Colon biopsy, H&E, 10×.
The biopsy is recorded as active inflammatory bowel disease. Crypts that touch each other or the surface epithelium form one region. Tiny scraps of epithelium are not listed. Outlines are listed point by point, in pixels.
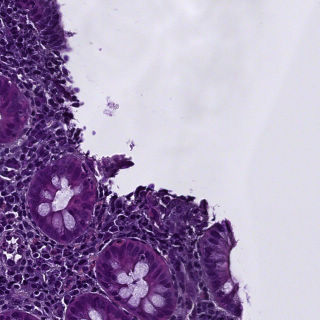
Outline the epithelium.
(0, 77) (1, 146) (12, 143) (19, 138) (28, 119) (29, 106) (21, 93)
(6, 0) (28, 13) (40, 37) (48, 46) (56, 51) (63, 50) (67, 43) (67, 35) (57, 0)
(64, 158) (36, 175) (28, 193) (28, 204) (33, 220) (45, 234) (58, 242) (69, 243) (86, 230) (97, 188) (78, 161)
(178, 292) (168, 267) (153, 250) (136, 241) (116, 243) (96, 262) (99, 282) (108, 297) (80, 297) (66, 319) (167, 319)
(225, 220) (215, 224) (201, 240) (200, 256) (215, 300) (231, 313) (240, 314) (244, 308) (241, 287) (232, 267) (237, 240) (231, 224)
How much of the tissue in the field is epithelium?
About 35%.